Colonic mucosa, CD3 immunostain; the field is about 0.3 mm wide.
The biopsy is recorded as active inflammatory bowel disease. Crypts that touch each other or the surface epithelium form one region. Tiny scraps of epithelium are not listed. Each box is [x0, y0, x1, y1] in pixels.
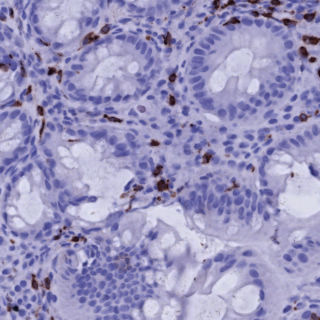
Epithelium:
[0, 120, 319, 319]
[0, 22, 36, 183]
[28, 0, 187, 107]
[185, 15, 303, 125]
Epithelium makes up about 65% of the tissue, in 4 regions, 3 cut by the border.